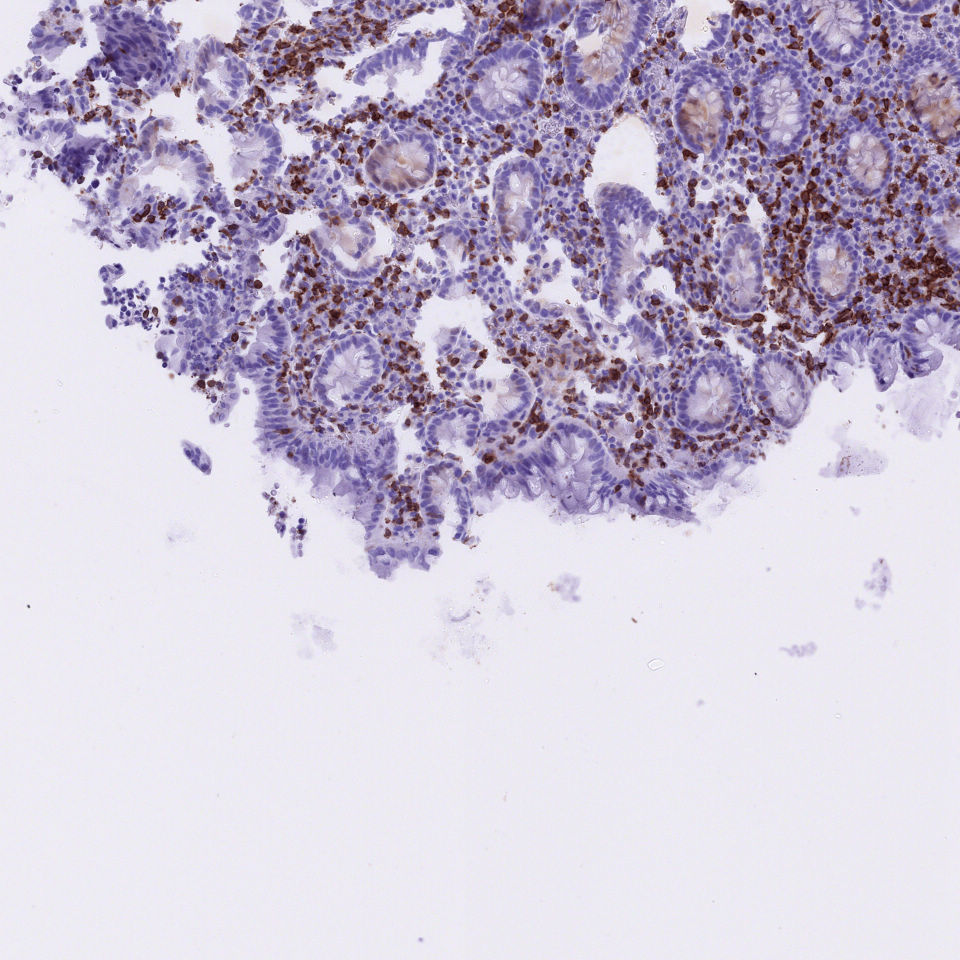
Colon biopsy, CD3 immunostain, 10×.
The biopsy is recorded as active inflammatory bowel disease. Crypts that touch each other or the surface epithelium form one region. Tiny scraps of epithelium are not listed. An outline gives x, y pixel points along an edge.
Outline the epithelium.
9,116 9,122 15,132 23,135 28,142 35,145 51,143 54,148 70,157 91,156 102,146 102,142 97,137 79,136 74,126 67,121 48,119 34,125 28,114 30,108 59,112 65,109 50,88 34,92
29,49 35,55 54,59 68,47 78,42 82,33 77,28 54,32 40,22 35,26 30,37
89,8 99,47 112,68 108,104 115,111 142,111 159,90 177,84 203,91 196,108 208,119 221,117 240,99 247,70 226,43 205,35 189,43 181,40 170,49 181,28 166,22 158,11 146,13 107,1
109,177 106,212 110,216 117,216 127,209 140,176 160,167 178,169 181,179 193,185 191,193 194,202 205,205 234,226 250,232 262,243 274,242 286,228 286,218 279,213 272,214 262,222 231,204 216,180 214,165 205,152 187,140 162,135 174,125 168,117 151,121 139,131 136,149 123,159
242,119 228,128 234,147 231,156 232,173 237,178 267,184 282,162 283,142 280,133 257,119
282,0 248,0 237,12 241,19 241,34 246,39 252,39 258,30 278,19 281,14
476,19 466,7 463,7 461,11 465,25 460,31 454,32 442,28 434,33 426,33 399,41 375,53 360,64 352,77 353,82 359,86 364,86 369,78 383,75 386,77 385,82 388,86 384,99 395,102 397,100 393,91 395,75 405,70 420,70 427,57 429,45 433,42 443,43 439,61 443,68 449,69 471,48 477,30
529,47 520,44 500,47 475,66 466,87 469,104 475,112 490,121 505,121 533,106 543,72 536,54
523,0 517,21 528,30 555,25 579,6 574,36 565,46 566,86 574,99 588,109 610,105 626,82 632,59 649,32 656,3 653,0
699,61 686,71 674,110 676,125 686,144 698,153 719,151 726,138 733,112 732,93 723,71 712,63
728,13 714,12 708,18 711,37 701,47 703,51 711,51 723,44 731,25 731,17
771,60 758,68 750,85 755,130 771,152 789,154 812,123 809,92 797,70
791,0 801,29 821,56 845,64 863,54 871,26 867,0
852,112 839,123 837,163 853,191 871,197 888,186 895,149 883,123 866,113
888,0 900,10 910,14 918,14 932,7 938,1 938,0
913,41 896,63 904,107 932,140 951,146 959,142 959,68 933,42
322,212 320,224 311,231 318,251 347,278 366,279 375,275 385,258 371,252 376,241 373,225 347,205 335,205
427,134 409,129 385,139 366,163 371,181 391,193 411,192 427,184 437,161 436,146
431,241 432,248 439,254 447,252 457,254 470,251 474,240 468,230 460,225 450,223 441,225
524,158 505,163 494,182 494,210 501,234 509,244 528,240 545,197 540,171
607,184 596,196 596,206 607,242 607,270 602,280 599,305 609,326 631,339 629,347 641,359 657,361 665,355 666,347 656,331 634,315 624,322 616,322 615,319 621,313 621,307 631,301 636,293 633,273 640,263 635,255 635,246 639,241 648,240 651,230 663,216 639,190 624,184
745,225 726,238 718,267 722,301 738,314 757,309 764,295 762,243 757,232
825,229 813,241 808,273 818,295 831,306 844,302 856,286 860,257 849,236 839,230
946,194 930,210 927,225 941,253 959,261 959,196
215,315 198,318 190,313 172,311 168,314 169,322 176,328 178,345 176,355 170,361 170,367 176,373 187,374 200,350 222,334 225,325
210,416 215,424 224,422 243,392 237,376 250,380 258,402 254,425 259,450 272,459 285,461 302,476 309,475 314,494 336,497 346,503 353,519 364,529 368,561 381,578 392,578 404,563 412,569 430,570 442,554 436,541 445,520 445,505 451,501 459,517 453,527 453,539 459,542 466,539 470,514 477,509 475,502 499,496 527,501 545,498 557,511 607,515 626,511 632,517 658,516 682,521 692,515 697,504 691,497 722,484 737,487 738,477 749,466 755,466 759,458 752,449 739,445 712,458 683,459 672,468 641,477 615,464 590,430 562,420 536,446 512,459 496,459 473,471 464,469 459,461 448,459 427,468 419,490 427,520 425,528 415,540 396,543 382,534 385,498 397,470 394,429 387,426 354,443 309,433 297,420 284,378 288,329 276,309 268,304 263,309 266,320 248,350 230,357 224,370 223,396
365,336 353,335 335,344 317,370 313,389 331,409 345,409 359,401 380,377 380,355
528,378 513,369 501,381 502,389 495,394 492,415 487,416 477,407 468,405 442,411 428,426 426,438 435,446 443,441 460,440 474,449 508,432 531,403 532,386
458,327 451,329 445,327 437,334 435,349 437,353 446,353 450,347 457,342 460,329
466,283 457,277 450,277 439,285 438,296 442,299 453,297 457,293 463,292 466,289
523,301 524,306 534,314 551,318 567,315 572,318 581,330 589,336 592,336 595,333 593,322 585,309 580,306 566,307 561,304 550,303 535,298 526,298
723,358 706,358 678,398 677,420 691,431 719,430 732,421 742,406 742,382 734,366
770,352 753,365 753,389 767,415 790,430 805,417 812,389 793,359 781,352
959,314 921,306 905,318 898,336 856,328 843,332 828,346 825,374 838,391 849,384 846,366 867,365 879,391 888,390 900,371 910,379 929,376 942,364 940,345 959,350
185,442 183,449 184,454 202,472 208,474 211,470 211,463 209,458 204,455 198,447 192,446 189,443
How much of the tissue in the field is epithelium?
About 40%.